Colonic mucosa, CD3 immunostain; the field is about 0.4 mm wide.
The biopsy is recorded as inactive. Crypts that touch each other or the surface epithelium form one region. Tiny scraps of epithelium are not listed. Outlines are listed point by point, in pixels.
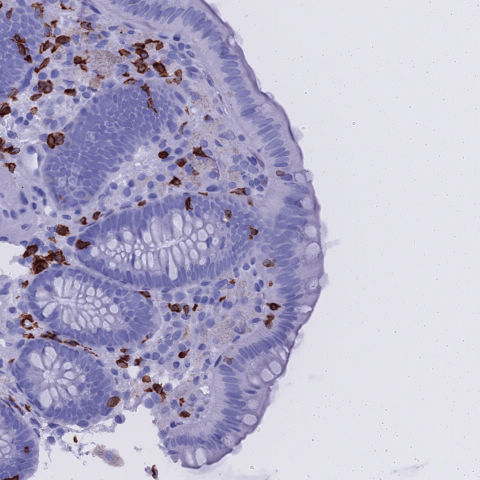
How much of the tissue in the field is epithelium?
About 60%.
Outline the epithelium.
(45, 6) (15, 0) (0, 8) (0, 109) (52, 33) (52, 15)
(94, 0) (141, 30) (187, 42) (261, 160) (266, 183) (258, 194) (169, 194) (93, 223) (75, 242) (80, 264) (37, 275) (23, 299) (35, 320) (94, 349) (134, 349) (160, 325) (155, 303) (137, 289) (181, 290) (256, 265) (270, 288) (270, 316) (218, 358) (205, 415) (158, 430) (170, 461) (200, 471) (235, 454) (259, 428) (327, 279) (322, 208) (287, 111) (262, 89) (237, 34) (205, 0)
(195, 92) (168, 80) (130, 80) (98, 94) (43, 156) (43, 184) (63, 212) (89, 207) (141, 151) (180, 130) (192, 116)
(27, 342) (11, 366) (11, 374) (38, 414) (53, 423) (81, 429) (111, 415) (120, 393) (100, 359) (44, 337)
(0, 397) (0, 479) (29, 479) (40, 464) (40, 443) (30, 425)